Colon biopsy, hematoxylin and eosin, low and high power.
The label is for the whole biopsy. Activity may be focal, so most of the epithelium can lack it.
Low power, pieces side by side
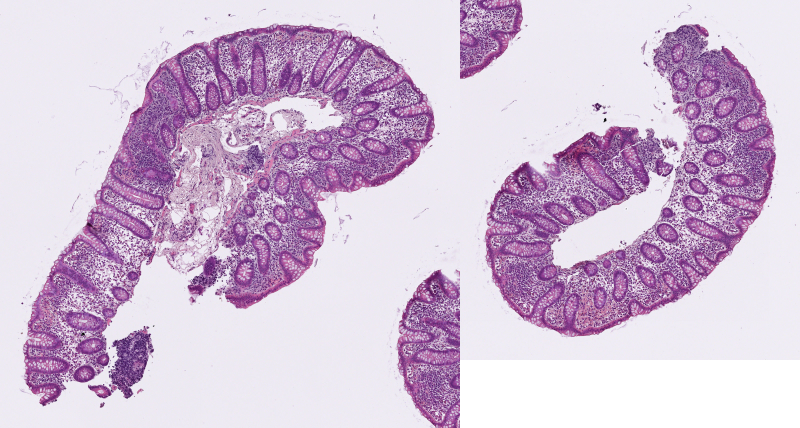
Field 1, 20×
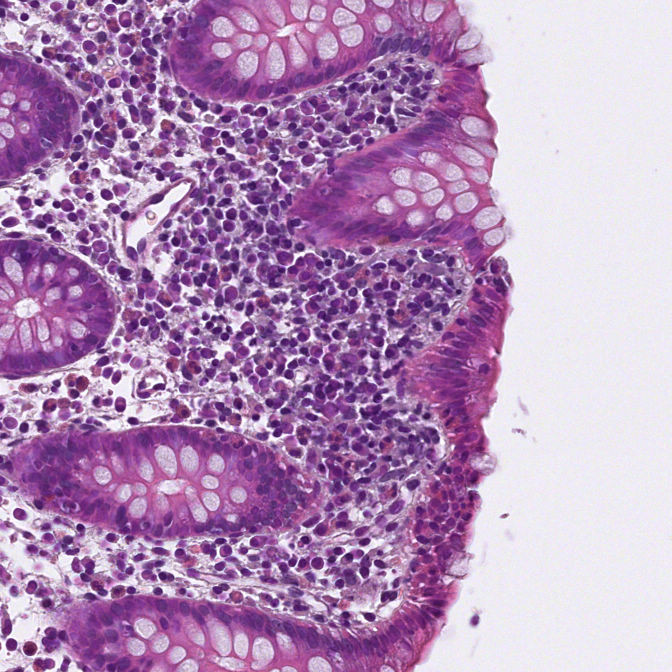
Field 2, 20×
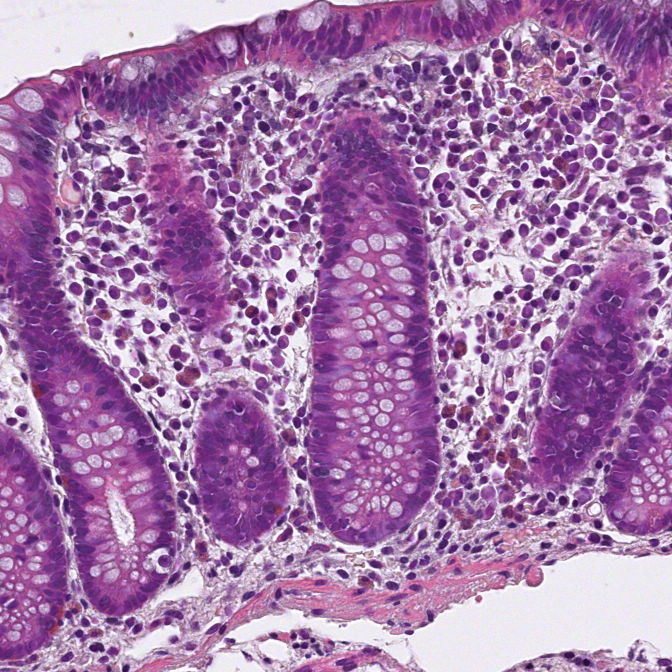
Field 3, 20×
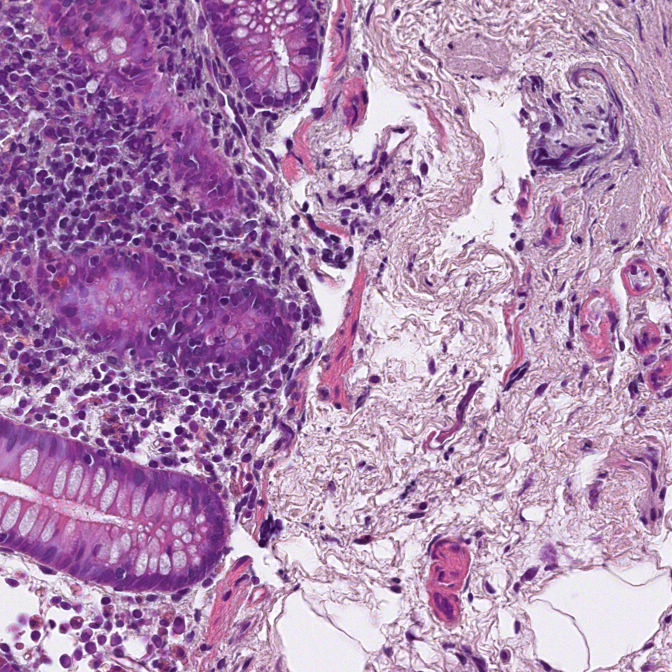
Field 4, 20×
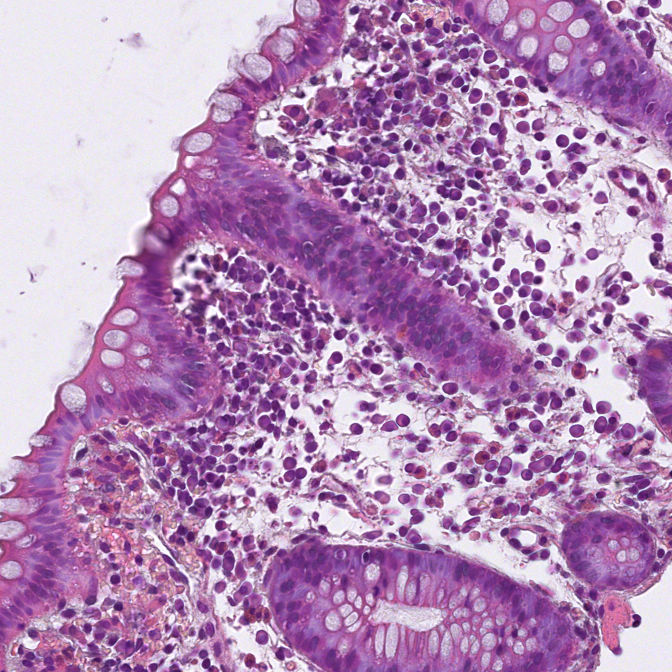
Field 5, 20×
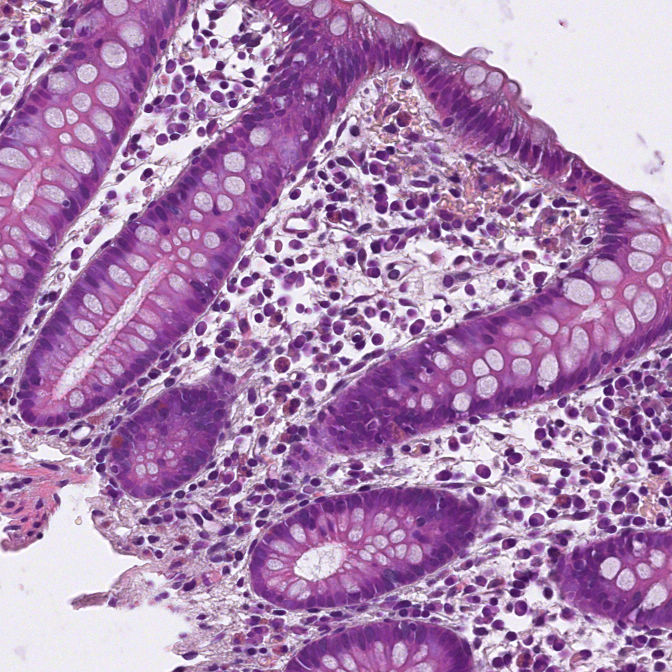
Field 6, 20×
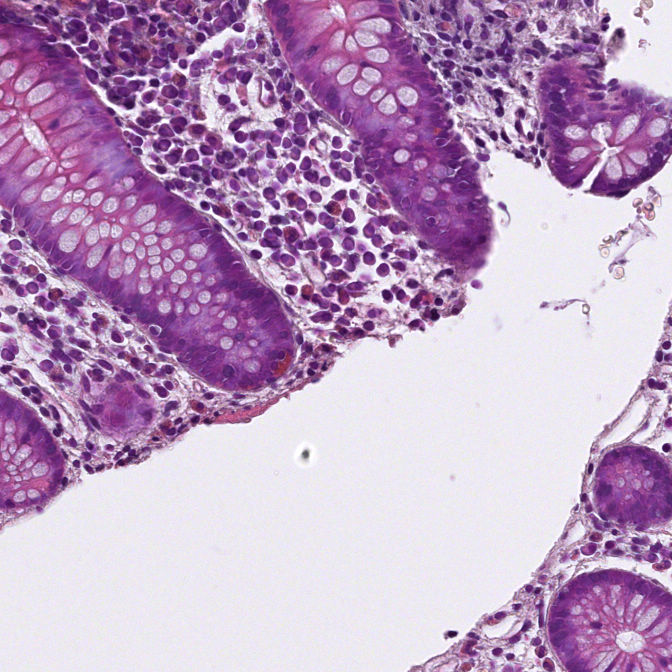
Colonic mucosa without active inflammation.